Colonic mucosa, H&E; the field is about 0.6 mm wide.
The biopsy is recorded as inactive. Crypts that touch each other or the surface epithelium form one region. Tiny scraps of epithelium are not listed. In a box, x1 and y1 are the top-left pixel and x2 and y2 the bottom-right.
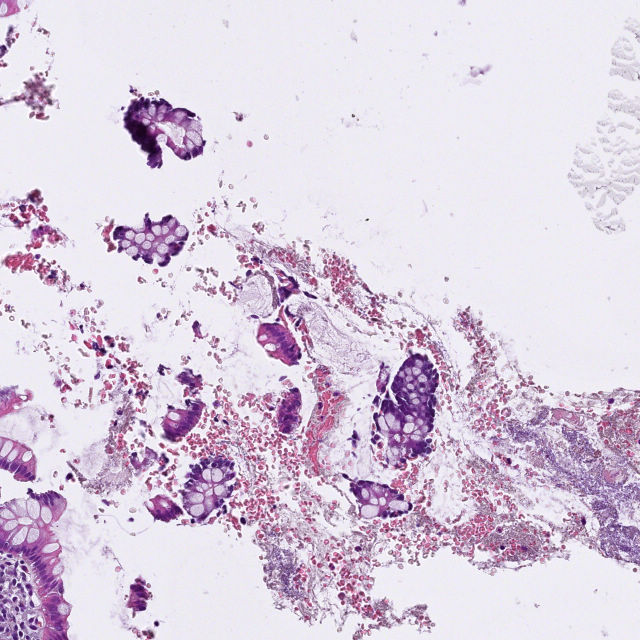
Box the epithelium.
x1=125 y1=98 x2=205 y2=161
x1=112 y1=216 x2=189 y2=267
x1=161 y1=373 x2=204 y2=442
x1=256 y1=322 x2=302 y2=366
x1=379 y1=354 x2=440 y2=461
x1=0 y1=489 x2=71 y2=639
x1=0 y1=435 x2=37 y2=482
x1=0 y1=387 x2=23 y2=422
x1=149 y1=456 x2=237 y2=523
x1=277 y1=392 x2=302 y2=434
x1=348 y1=480 x2=413 y2=519
x1=127 y1=578 x2=150 y2=611
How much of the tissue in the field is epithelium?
About 15%.